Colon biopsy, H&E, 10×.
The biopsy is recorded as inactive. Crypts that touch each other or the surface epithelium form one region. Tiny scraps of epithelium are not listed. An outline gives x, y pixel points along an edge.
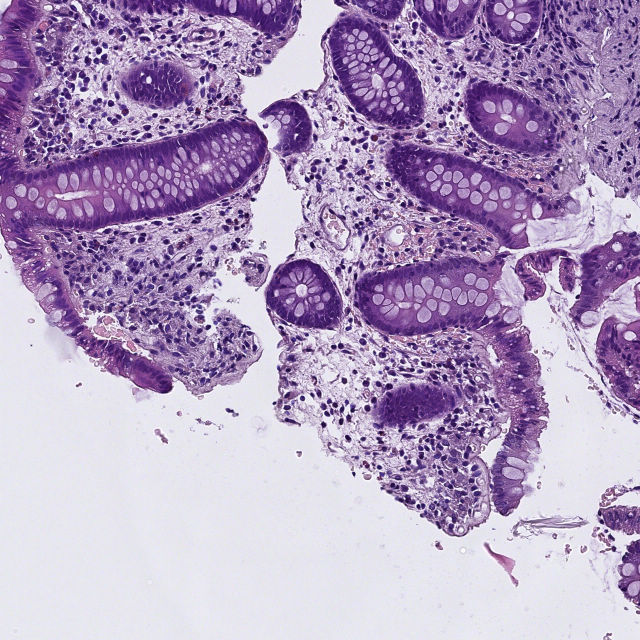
Epithelium:
12,0 0,17 0,227 5,247 50,325 112,374 167,394 174,383 160,365 92,333 49,261 40,234 90,233 197,210 242,188 261,166 268,139 256,123 232,119 177,137 108,147 44,168 23,168 18,149 29,97 40,77 32,29 43,14 44,0
114,0 121,9 151,16 166,14 177,8 193,8 211,16 239,19 255,29 270,35 276,34 286,27 295,1
120,80 120,89 125,96 155,110 180,105 191,96 194,87 190,74 183,67 161,60 145,62
279,100 260,115 277,130 277,149 282,154 288,156 302,153 308,148 312,139 313,126 310,118 300,104 288,99
341,19 332,29 329,50 351,104 367,119 396,129 419,122 426,100 415,70 375,26 358,16
354,0 364,11 385,21 390,21 398,17 402,12 407,0
413,0 417,12 425,24 437,35 447,40 460,38 468,32 474,24 482,0
467,93 468,121 485,140 532,156 555,148 558,131 551,114 525,94 491,82 476,84
487,0 485,16 496,38 511,45 520,45 535,35 541,21 542,0
398,143 385,163 394,180 423,203 482,227 506,249 490,258 453,256 369,273 355,288 356,306 369,324 395,338 466,328 492,348 499,363 495,392 510,424 493,462 490,492 497,511 507,516 526,495 545,410 523,320 515,306 502,301 496,285 511,252 530,246 532,223 559,220 581,207 568,194 539,193 461,155
524,254 514,268 523,287 523,300 535,301 545,294 545,277 556,265 558,278 566,288 579,284 580,291 572,308 572,318 584,329 597,325 594,317 600,313 612,293 629,283 633,284 631,292 636,316 628,321 616,316 608,317 597,335 596,356 616,396 639,410 638,235 634,232 616,234 611,240 586,252 580,259 578,277 575,275 574,260 560,248
276,272 265,292 270,309 291,324 309,330 328,330 339,324 343,303 336,285 320,265 299,259
375,425 399,429 439,418 460,403 464,393 445,386 405,385 389,392 374,408
602,512 601,521 610,529 631,535 639,535 639,507 617,505
627,548 615,570 618,576 616,582 618,589 626,599 639,607 639,540
Epithelium makes up about 40% of the tissue, in 15 regions, 8 cut by the border.